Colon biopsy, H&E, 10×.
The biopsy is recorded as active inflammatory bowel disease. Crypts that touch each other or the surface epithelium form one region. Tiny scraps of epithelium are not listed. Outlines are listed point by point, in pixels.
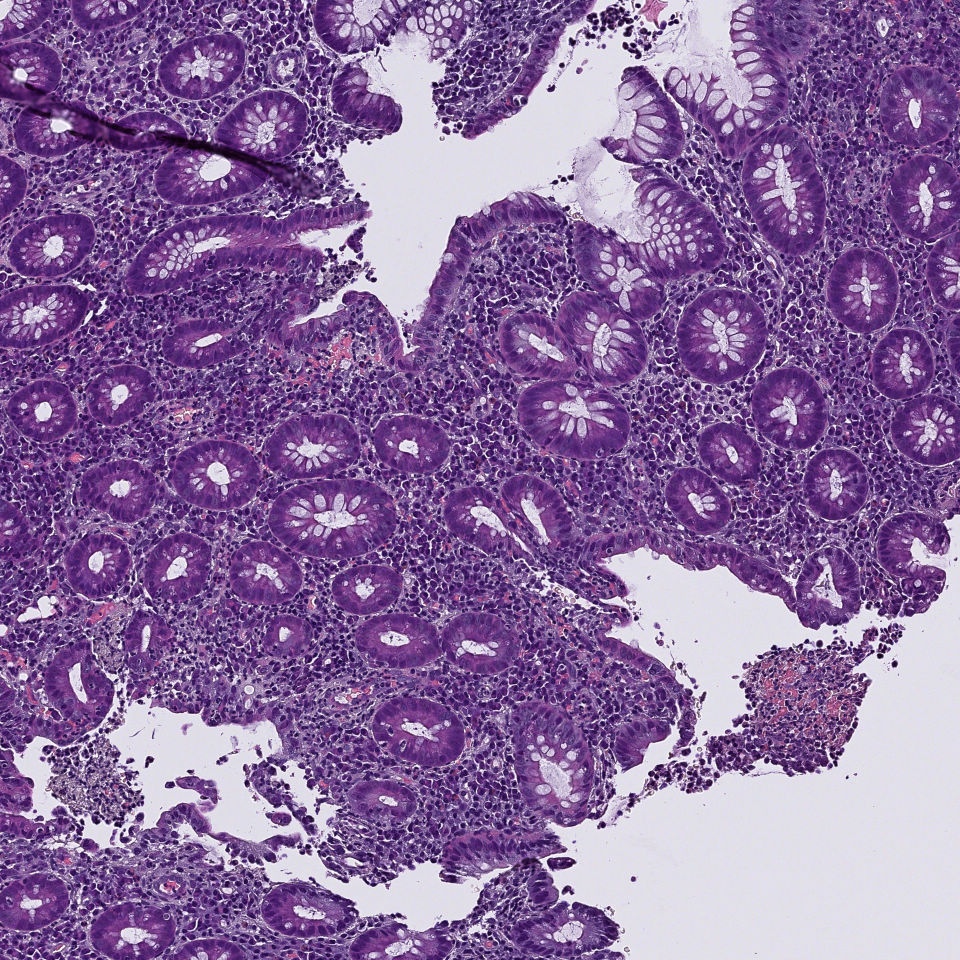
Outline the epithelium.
0,49 0,97 16,102 33,102 56,88 61,78 61,64 53,50 36,42 12,44
0,42 36,29 51,12 53,0 9,0 8,10 0,18
15,126 18,145 43,158 60,156 89,144 101,130 97,116 75,101 47,101 30,106
71,6 78,24 98,31 141,14 154,0 72,0
307,110 288,93 264,91 242,102 212,142 189,141 179,123 154,111 121,120 108,138 128,152 172,149 155,179 159,194 178,205 209,205 259,188 305,136; excluding 230,163 229,171 214,180 206,180 201,176 200,171 202,167 213,157 225,159
243,44 233,36 218,34 189,40 163,60 159,68 161,82 173,95 189,100 218,94 241,74 245,65
314,26 325,44 346,55 387,47 399,34 423,34 441,57 459,46 487,4 475,0 383,0 372,18 362,23 355,14 356,0 318,0
348,65 337,77 331,90 333,105 338,113 349,122 374,126 388,134 398,130 402,123 399,105 371,89 369,75 362,67
597,0 569,0 567,8 561,11 536,37 518,80 501,98 467,126 468,134 476,137 522,109 548,71 549,66 555,62 566,29 593,7
812,0 741,0 732,14 732,56 751,93 744,106 730,100 726,89 717,86 716,76 701,74 692,87 692,77 676,66 666,72 662,84 641,65 623,71 619,87 631,92 627,99 634,104 634,127 628,137 610,136 602,144 616,160 633,167 638,207 650,222 649,235 642,242 630,241 612,230 579,223 575,252 590,289 572,295 555,322 538,314 520,314 501,330 509,364 542,379 524,393 518,414 524,429 545,450 593,459 616,452 627,442 627,412 602,387 626,383 644,369 648,348 641,325 662,305 667,285 709,271 726,251 713,213 663,169 684,144 677,105 706,126 725,153 733,157 750,148 743,190 773,247 801,255 820,239 826,199 814,159 797,132 771,127 787,108 789,82 783,67 796,64 817,39
908,67 893,75 886,84 880,119 888,136 898,143 919,147 932,144 948,133 955,122 959,100 955,90 933,70
0,155 0,221 18,205 26,190 23,170 12,160
91,222 77,213 57,214 36,221 12,242 10,261 19,272 30,277 51,279 76,268 93,247 95,231
562,213 546,198 521,191 471,216 459,218 449,234 424,310 414,325 409,351 392,314 371,293 349,292 332,314 301,321 309,309 314,281 323,262 320,253 305,246 301,237 362,222 369,212 368,205 361,200 332,206 318,204 283,219 218,215 185,221 156,237 127,272 127,283 133,291 151,295 229,268 283,272 289,275 288,289 273,310 259,314 250,323 253,339 266,339 284,349 308,354 327,347 353,323 360,308 367,307 373,314 374,333 383,360 391,367 411,373 423,368 438,351 443,316 477,248 504,227 549,222 560,218
853,249 835,264 828,282 829,306 851,329 869,333 892,318 898,300 898,280 884,256 868,249
933,156 919,156 901,167 891,180 888,210 898,227 923,241 959,219 959,179
959,232 938,243 927,264 927,277 935,296 952,310 959,310
88,298 69,285 30,286 11,292 0,300 0,346 29,349 65,337 83,322
39,381 12,398 8,404 8,413 24,435 40,442 49,442 64,436 74,425 77,406 62,384
145,370 124,365 99,376 88,389 88,406 94,417 116,426 145,411 155,401 155,385
163,342 169,360 198,369 238,353 245,344 245,331 233,320 192,320 175,328
726,288 701,296 678,329 679,353 688,369 715,384 747,373 767,343 767,321 745,294
781,369 756,389 753,416 760,432 772,442 803,450 815,444 826,427 826,402 809,374 797,368
915,330 898,329 891,332 877,347 872,361 876,386 896,400 921,392 934,375 930,347
959,314 950,325 948,333 949,354 953,368 959,376
0,499 0,557 17,560 31,553 37,540 18,510
87,473 80,484 80,498 117,521 134,522 157,499 154,475 131,460 101,465
178,458 172,471 174,486 187,500 208,509 241,506 252,498 260,483 258,462 247,449 234,442 204,441
266,445 271,469 293,480 332,474 348,467 360,453 355,429 345,418 334,414 294,417
395,512 387,494 370,482 321,481 285,493 269,525 307,556 349,558 381,546 395,530
378,427 374,438 378,456 396,470 409,474 432,471 448,456 446,435 428,420 403,416 384,421
444,507 448,526 465,542 502,558 525,561 532,567 537,565 537,544 552,559 574,562 606,579 623,598 629,592 627,583 603,563 642,548 667,555 691,570 702,572 724,567 754,591 780,598 803,625 815,630 823,624 835,627 847,623 861,606 857,567 839,548 824,548 811,556 793,588 763,562 729,544 684,546 646,528 585,537 574,527 556,491 527,475 510,480 499,496 483,487 463,489 454,493
679,471 666,489 666,499 681,523 697,533 706,534 720,530 730,514 730,505 723,491 710,477 697,469 685,468
700,438 700,456 716,475 734,485 758,477 762,451 743,429 720,423 709,428
843,449 818,454 809,463 804,480 804,493 812,510 834,521 854,514 868,495 865,467 855,455
927,395 909,402 897,413 892,435 899,449 911,459 939,466 959,458 959,409 945,398
88,643 77,640 62,650 45,676 45,692 65,722 54,723 24,714 15,702 14,691 0,677 0,728 43,737 63,746 89,734 110,711 114,690 95,665
109,534 85,536 66,559 66,571 71,585 81,594 93,599 116,591 131,564 125,544
151,611 137,612 125,632 129,667 138,676 152,672 171,643 171,633 166,620
187,533 169,537 151,553 144,569 144,583 154,598 178,603 198,594 211,570 211,548 202,539
237,551 230,568 230,581 242,598 262,605 279,604 291,599 300,589 299,565 279,548 266,542 252,542
273,619 263,638 267,651 280,658 298,656 312,640 309,625 294,616 280,616
397,572 382,565 352,568 336,577 332,592 338,604 349,612 361,615 377,612 400,596 402,578
356,633 361,653 398,669 419,667 445,656 460,668 492,675 507,668 518,654 515,634 498,618 485,613 458,617 441,632 419,617 388,614 372,618
601,624 595,630 595,637 607,652 621,661 627,662 639,668 644,673 654,677 678,699 682,717 679,721 679,736 676,745 680,748 684,748 692,740 695,724 695,704 688,690 657,658 635,645 626,643 621,639 612,636 610,628 605,624
902,514 888,521 878,534 878,558 889,573 901,580 908,594 929,602 943,591 945,574 937,567 921,564 911,549 917,539 932,553 943,554 950,545 950,535 942,520 934,515
0,747 0,834 43,841 68,833 74,818 62,805 51,812 53,818 47,821 24,816 33,807 34,781 21,774 14,753
374,718 376,738 400,759 439,767 453,761 464,748 463,725 457,716 426,699 397,697
523,704 511,717 515,771 524,802 530,811 556,825 579,825 588,812 593,786 592,755 578,729 563,713 539,702
668,723 660,719 644,719 623,727 615,743 615,756 624,771 640,765 651,744 666,739 671,733
65,885 45,874 16,881 0,894 0,920 12,929 26,931 54,922 64,914 69,903
126,847 137,858 161,851 168,842 180,836 179,829 184,824 198,836 208,836 218,841 232,859 240,858 254,865 263,866 265,863 274,863 279,858 279,852 283,847 300,846 302,839 299,835 278,834 255,842 226,832 216,833 194,805 183,803 163,813 153,828 136,831 129,838
176,780 176,784 182,789 194,790 202,799 210,800 215,804 218,802 218,791 212,781 196,776 179,777
260,908 271,927 294,938 328,937 344,931 355,919 351,901 301,881 282,884
350,796 353,808 371,820 397,824 410,817 416,808 416,795 396,781 364,783
443,854 441,876 453,884 508,866 527,870 534,914 513,933 522,948 544,957 618,959 611,948 618,937 616,924 595,907 559,899 552,873 569,869 577,861 565,855 565,846 554,832 471,835 455,841
92,928 95,947 113,959 153,959 163,953 175,934 175,924 163,910 134,904 110,909
246,959 238,946 220,938 191,942 168,959
353,959 444,959 452,942 442,924 414,931 403,923 390,922 362,934 352,945
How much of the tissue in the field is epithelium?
About 40%.